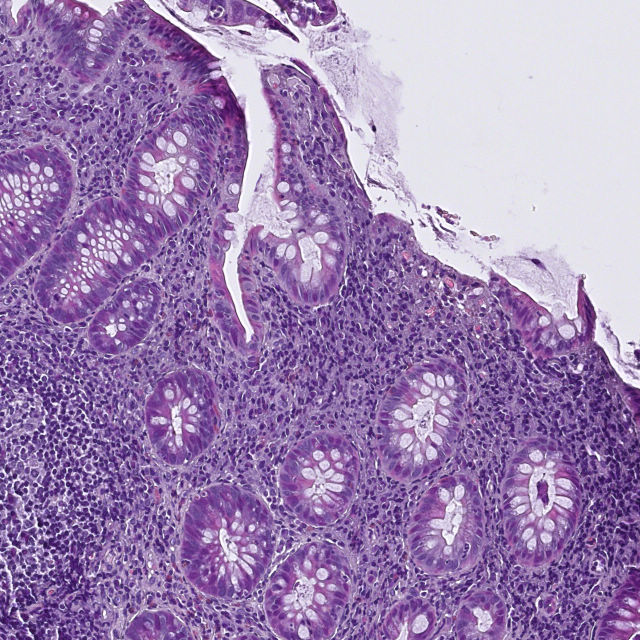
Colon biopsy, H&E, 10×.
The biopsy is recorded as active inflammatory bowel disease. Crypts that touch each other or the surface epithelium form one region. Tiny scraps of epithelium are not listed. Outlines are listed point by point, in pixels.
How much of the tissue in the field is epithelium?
About 35%.
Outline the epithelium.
0,0 0,27 8,36 38,30 79,85 95,82 122,42 139,34 163,52 182,89 181,106 135,150 121,196 93,204 42,266 35,293 51,316 66,324 85,318 209,196 217,209 208,247 212,309 225,339 240,352 255,353 265,331 254,274 258,262 266,262 299,301 320,304 336,291 348,249 344,214 306,172 296,112 274,84 263,83 274,135 271,194 280,211 291,215 286,236 258,225 245,238 237,274 252,329 247,340 223,267 237,236 229,216 239,210 248,124 217,59 145,0 120,0 105,14 77,0 29,0 15,16 12,0; excluding 174,159 181,169 174,173 173,188 169,192 162,192 156,180 156,174 152,168 159,162
165,0 175,0 179,8 189,13 202,12 205,22 213,26 249,25 257,30 278,31 286,36 291,34 287,22 301,30 310,26 323,26 332,21 338,11 334,0 272,0 286,17 282,22 248,0
292,57 289,61 299,68 310,79 317,90 322,95 324,100 324,107 326,109 327,114 335,127 336,133 342,144 346,146 348,144 348,140 346,137 344,127 340,120 340,117 334,109 331,95 323,83 314,73 314,71 306,63 299,58
56,147 0,158 0,286 49,241 68,210 76,179
370,222 370,229 375,234 378,234 384,229 398,230 404,233 408,233 412,230 404,221 391,215 381,213 376,215
156,283 143,278 130,284 95,317 88,336 98,351 122,354 145,338 162,300
197,369 180,370 159,381 146,405 150,441 160,458 174,466 204,452 220,425 214,383
447,359 408,371 381,405 377,454 384,468 397,478 411,480 434,472 459,441 466,415 467,378 460,367
487,284 491,295 510,316 526,344 535,353 551,357 583,347 593,340 597,315 583,286 577,289 576,316 569,318 565,313 558,316 551,314 527,293 499,275 494,275
620,379 618,388 631,411 634,421 639,427 639,388
223,484 190,505 182,528 180,562 196,587 235,600 250,592 268,568 275,550 275,523 259,498
322,431 289,453 280,474 284,500 300,519 325,528 345,512 355,492 360,462 347,439
464,475 447,477 431,489 410,524 412,555 436,574 467,567 486,542 484,503 476,484; excluding 453,503 455,505 455,512 461,516 461,521 453,541 448,544 443,536 442,529 435,526 434,522 444,520 447,515 447,506 450,503
546,437 526,443 508,465 502,488 508,544 513,555 531,567 563,551 583,509 584,490 567,449
126,632 126,639 195,639 190,631 167,611 146,612 139,616
336,545 322,541 303,546 271,577 265,610 282,638 326,639 337,627 352,573
433,609 420,599 403,600 380,624 378,639 396,639 403,626 407,628 407,639 429,639 436,625
479,591 461,608 455,623 456,637 501,639 506,629 506,605 495,593
639,570 625,580 601,620 596,639 639,639